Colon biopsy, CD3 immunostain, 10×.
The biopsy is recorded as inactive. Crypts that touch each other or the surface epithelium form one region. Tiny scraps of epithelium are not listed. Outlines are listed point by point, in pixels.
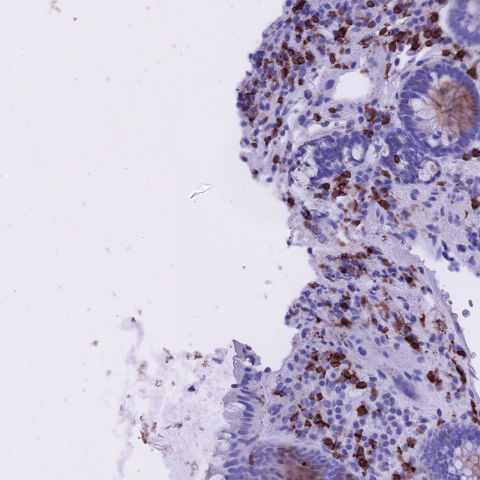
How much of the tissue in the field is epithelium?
About 20%.
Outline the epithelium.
475,84 448,63 424,66 401,90 399,116 404,131 394,125 370,123 344,134 307,140 289,157 289,185 296,193 308,195 353,168 388,170 404,186 435,183 443,175 438,159 462,155 479,137 479,94
455,0 448,14 448,26 460,41 470,46 479,46 479,0
234,339 234,382 223,399 226,423 215,435 204,479 367,479 319,449 261,438 261,359
433,431 420,449 419,465 431,479 479,479 478,426 454,422